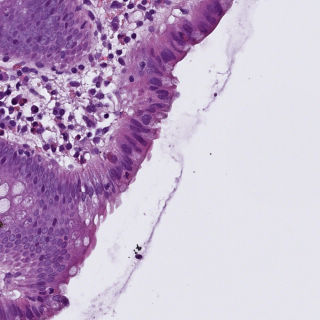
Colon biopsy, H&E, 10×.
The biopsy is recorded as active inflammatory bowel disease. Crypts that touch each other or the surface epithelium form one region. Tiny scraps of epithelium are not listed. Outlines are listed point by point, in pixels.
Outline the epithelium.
234,0 181,5 132,48 117,83 121,120 105,151 85,167 65,169 0,137 0,267 9,294 0,297 0,319 50,319 67,306 67,285 95,248 100,225 136,177 179,94 177,64 216,29
0,0 0,56 62,68 82,61 91,49 92,28 76,0
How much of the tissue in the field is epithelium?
About 60%.